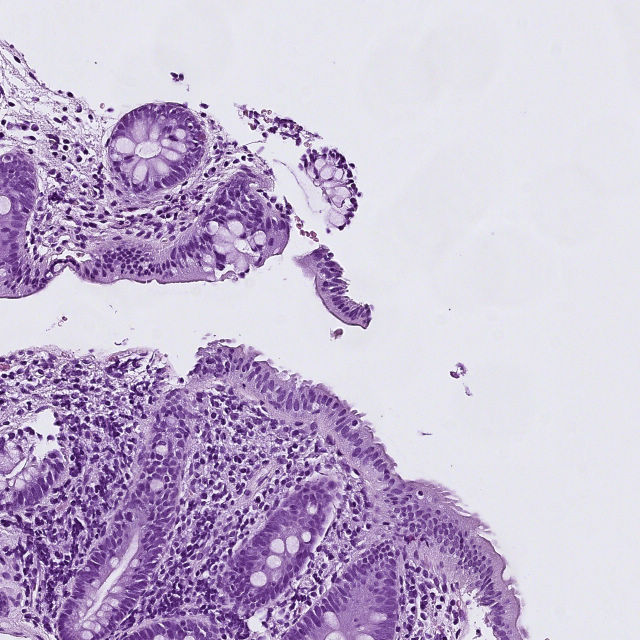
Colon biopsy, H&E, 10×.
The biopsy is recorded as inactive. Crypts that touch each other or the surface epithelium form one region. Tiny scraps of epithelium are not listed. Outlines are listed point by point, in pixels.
Epithelium:
(179, 104) (138, 107) (118, 122) (107, 140) (109, 170) (132, 192) (153, 196) (179, 185) (199, 167) (208, 139) (196, 117)
(0, 157) (0, 299) (37, 294) (66, 268) (100, 285) (235, 283) (281, 256) (290, 240) (291, 216) (283, 210) (267, 214) (254, 180) (238, 175) (222, 184) (203, 218) (166, 250) (126, 238) (103, 243) (81, 261) (53, 258) (26, 247) (39, 187) (35, 164) (24, 152)
(310, 146) (300, 157) (297, 167) (314, 187) (321, 190) (330, 207) (326, 229) (330, 232) (332, 228) (342, 231) (351, 224) (359, 205) (357, 199) (363, 195) (353, 174) (356, 165) (349, 162) (336, 147) (316, 149)
(303, 257) (299, 265) (314, 280) (315, 290) (330, 313) (347, 325) (367, 326) (371, 321) (370, 312) (347, 295) (349, 290) (343, 270) (331, 253) (318, 248)
(198, 348) (192, 375) (200, 379) (229, 378) (253, 397) (283, 413) (322, 419) (357, 469) (373, 484) (376, 497) (386, 507) (400, 541) (435, 551) (462, 575) (467, 590) (481, 607) (488, 609) (484, 621) (494, 639) (523, 639) (520, 634) (522, 607) (512, 581) (504, 576) (505, 560) (480, 534) (480, 528) (485, 525) (474, 515) (463, 515) (463, 510) (455, 505) (457, 500) (448, 497) (451, 493) (446, 488) (404, 479) (371, 428) (348, 403) (323, 385) (286, 378) (268, 360) (257, 360) (258, 351) (243, 345) (232, 346) (229, 338) (216, 339)
(28, 425) (0, 435) (0, 514) (40, 502) (67, 469) (57, 451) (41, 459) (33, 454) (43, 435)
(169, 398) (154, 415) (141, 457) (142, 480) (117, 524) (103, 530) (56, 623) (60, 639) (111, 635) (156, 574) (175, 520) (191, 431) (186, 413)
(334, 480) (320, 477) (301, 486) (229, 562) (227, 592) (243, 610) (262, 609) (300, 574) (328, 523)
(217, 638) (208, 631) (204, 631) (200, 625) (195, 621) (184, 620) (181, 622) (165, 621) (162, 623) (153, 623) (143, 627) (125, 639) (217, 639)
(399, 543) (372, 545) (281, 639) (328, 639) (332, 635) (342, 639) (394, 639) (402, 560)
Epithelium makes up about 45% of the tissue, in 10 regions, 6 cut by the border.